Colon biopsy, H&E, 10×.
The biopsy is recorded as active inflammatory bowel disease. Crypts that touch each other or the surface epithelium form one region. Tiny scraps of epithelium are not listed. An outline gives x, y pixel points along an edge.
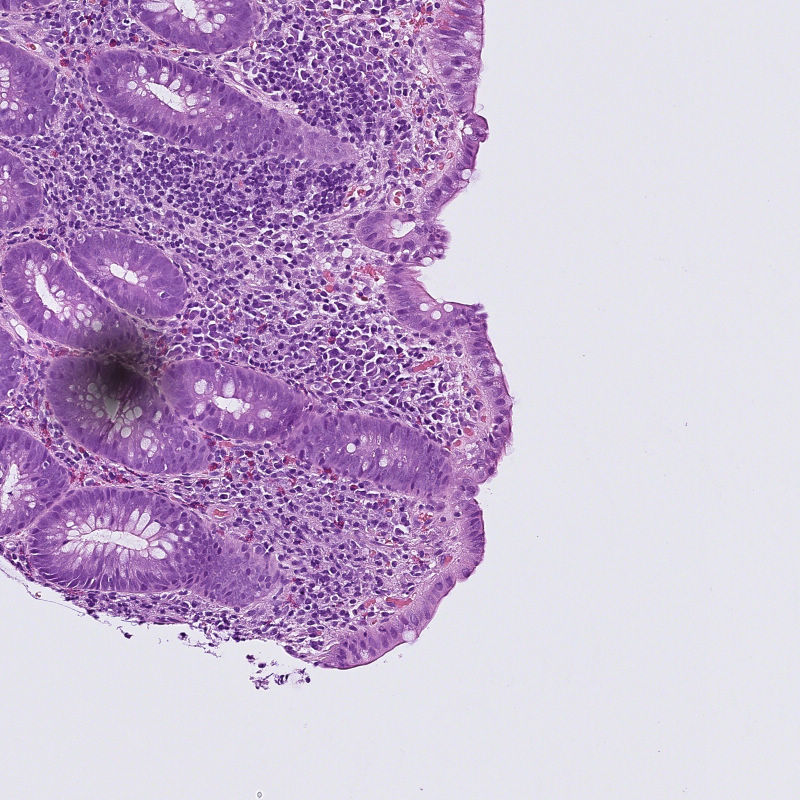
Epithelium makes up about 40% of the tissue, in 11 regions, 7 cut by the border.
Epithelium:
(0, 41) (0, 134) (36, 133) (58, 113) (57, 75) (36, 56)
(0, 12) (26, 10) (46, 5) (55, 0) (0, 0)
(92, 61) (91, 88) (112, 113) (174, 143) (289, 153) (317, 143) (295, 119) (171, 59) (111, 50); excluding (147, 85) (149, 83) (164, 86) (181, 98) (183, 109) (181, 111) (174, 109) (160, 99) (147, 87)
(131, 0) (134, 13) (153, 32) (211, 55) (246, 42) (258, 21) (249, 0) (190, 0) (196, 11) (193, 17) (185, 15) (175, 0)
(484, 0) (449, 0) (428, 36) (429, 60) (438, 66) (440, 80) (463, 123) (450, 167) (419, 211) (376, 211) (357, 232) (367, 247) (388, 256) (384, 288) (397, 319) (416, 331) (460, 336) (491, 408) (491, 430) (483, 439) (480, 456) (471, 463) (473, 470) (456, 465) (446, 451) (407, 425) (353, 413) (319, 416) (302, 396) (249, 370) (196, 359) (171, 366) (162, 379) (176, 410) (204, 429) (253, 443) (281, 441) (302, 459) (314, 460) (343, 476) (423, 500) (450, 502) (459, 524) (456, 565) (410, 599) (404, 611) (376, 627) (341, 635) (322, 662) (328, 669) (366, 666) (404, 643) (415, 642) (441, 601) (484, 558) (485, 525) (476, 496) (511, 440) (509, 388) (488, 335) (486, 315) (477, 305) (438, 301) (419, 279) (425, 261) (437, 259) (446, 248) (449, 237) (438, 216) (467, 186) (480, 144) (488, 134) (485, 119) (475, 111) (483, 64)
(0, 147) (0, 230) (12, 230) (31, 221) (43, 200) (22, 162)
(4, 259) (2, 286) (32, 332) (103, 353) (130, 350) (139, 340) (134, 325) (49, 248) (39, 243) (20, 245); excluding (37, 275) (41, 275) (43, 277) (50, 294) (62, 304) (62, 309) (60, 312) (56, 313) (43, 303) (42, 299) (36, 290)
(72, 248) (75, 266) (132, 314) (162, 319) (182, 307) (187, 293) (183, 278) (153, 246) (130, 235) (104, 231) (86, 236)
(0, 325) (1, 402) (6, 399) (8, 393) (16, 386) (21, 364) (18, 359) (18, 354) (15, 348) (15, 341) (13, 337)
(52, 366) (47, 400) (67, 433) (92, 452) (154, 475) (199, 472) (214, 459) (214, 442) (177, 420) (142, 376) (84, 355)
(0, 428) (0, 538) (41, 516) (28, 546) (45, 586) (126, 594) (186, 589) (241, 609) (283, 581) (272, 561) (151, 492) (97, 487) (62, 500) (66, 469) (32, 436); excluding (82, 537) (96, 530) (108, 530) (111, 532) (129, 533) (142, 538) (147, 542) (147, 546) (141, 549) (133, 549) (113, 542) (83, 540)